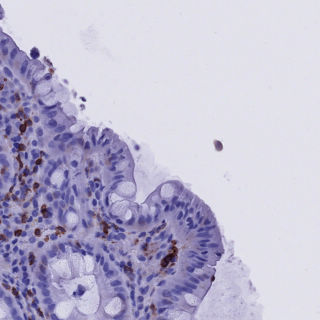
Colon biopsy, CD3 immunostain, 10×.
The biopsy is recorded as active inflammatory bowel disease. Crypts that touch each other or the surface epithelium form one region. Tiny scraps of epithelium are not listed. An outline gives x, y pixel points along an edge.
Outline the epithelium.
(0, 24) (0, 59) (26, 84) (45, 126) (52, 161) (43, 175) (43, 191) (59, 222) (71, 230) (89, 228) (73, 161) (80, 156) (96, 157) (103, 165) (104, 204) (109, 216) (137, 231) (167, 223) (181, 242) (179, 271) (157, 293) (153, 319) (199, 319) (224, 251) (223, 235) (211, 208) (176, 179) (154, 186) (140, 181) (129, 145) (108, 127) (81, 121) (71, 93) (53, 68) (35, 50) (22, 49)
(1, 137) (0, 137) (0, 195) (10, 181) (10, 176) (12, 172) (11, 156) (8, 148) (3, 142)
(41, 255) (35, 278) (49, 319) (130, 319) (124, 282) (95, 244) (66, 239)
(0, 287) (0, 319) (23, 319) (12, 297)
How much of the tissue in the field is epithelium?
About 55%.